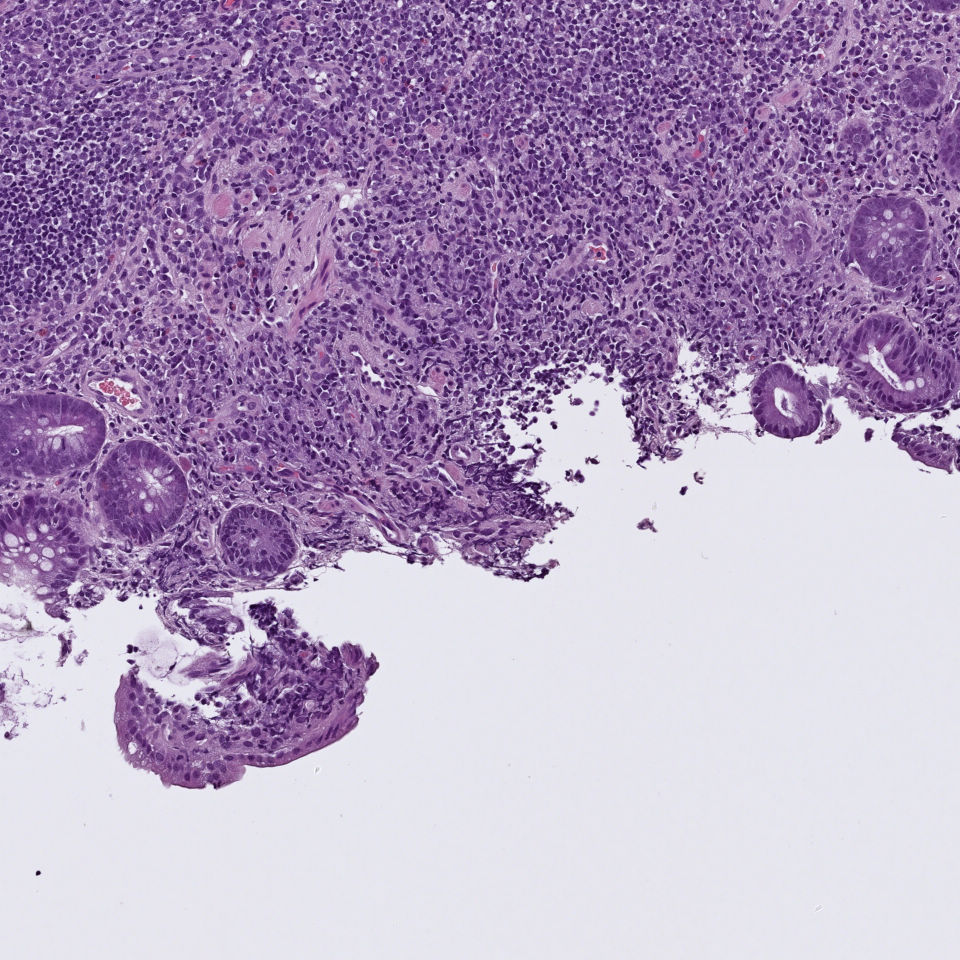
Colonic mucosa, H&E; the field is about 0.9 mm wide.
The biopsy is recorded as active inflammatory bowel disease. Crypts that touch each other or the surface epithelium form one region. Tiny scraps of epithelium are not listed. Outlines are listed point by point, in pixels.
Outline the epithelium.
852,123 843,132 843,142 853,150 866,148 873,139 871,130 862,122
938,70 924,66 913,70 902,80 900,96 909,108 922,110 931,106 938,99 945,84 945,79
918,0 926,8 944,14 950,14 959,9 959,0
959,110 953,122 941,134 939,141 941,163 948,173 959,181
790,227 781,234 781,251 788,263 801,267 806,264 813,254 813,240 806,229
874,196 856,213 848,247 871,281 903,288 914,283 922,270 930,238 927,217 909,197
769,367 751,389 750,405 757,423 766,432 783,439 813,433 824,413 822,395 814,384 790,366 776,364
840,344 838,364 845,377 874,403 897,413 938,408 959,388 956,357 924,342 900,318 871,316
35,492 0,513 0,582 9,584 21,574 35,599 58,618 93,552 90,516 72,496
0,404 0,477 49,478 79,469 97,456 107,435 100,411 68,395 28,392
133,440 118,446 98,471 96,501 99,519 124,542 142,547 158,541 177,523 189,491 173,458 152,442
236,507 219,531 221,556 228,571 251,583 270,580 287,571 298,552 289,525 268,509 256,505
893,431 891,439 913,460 950,475 955,470 959,472 959,438 923,424 911,430 898,426
175,596 178,607 188,610 189,618 203,625 212,634 235,635 245,630 245,622 240,616 234,614 228,607 213,603 214,599 231,598 233,594 228,590 188,589
379,663 374,655 366,657 360,646 345,644 339,659 363,684 345,694 324,728 301,742 259,754 211,755 168,743 147,717 148,697 143,684 130,674 120,682 115,695 117,741 128,762 139,769 152,772 167,785 201,790 210,785 219,789 239,780 247,766 260,769 283,766 347,735 357,726 357,707 365,701 365,684 375,674
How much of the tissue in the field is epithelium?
About 10%.